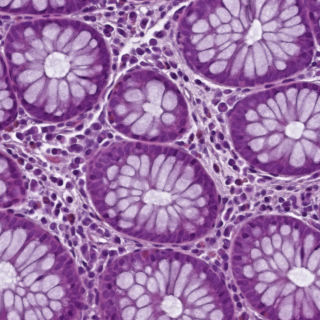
Colonic mucosa, H&E; the field is about 0.3 mm wide.
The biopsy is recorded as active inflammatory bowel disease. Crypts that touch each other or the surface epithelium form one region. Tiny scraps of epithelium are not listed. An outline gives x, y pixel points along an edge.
Epithelium:
0,0 2,13 36,17 16,24 0,50 0,132 16,121 20,105 53,124 91,110 105,93 111,54 95,28 65,16 94,0; excluding 51,55 62,54 68,61 69,68 63,76 55,77 49,76 47,74 46,64 48,58
132,70 117,82 107,108 115,128 132,141 115,143 92,161 89,194 103,219 126,236 167,245 195,241 214,227 221,201 201,163 167,145 189,129 186,99 161,73
177,31 182,56 196,73 249,88 310,63 319,44 319,0 197,0
316,83 282,85 251,94 236,105 229,121 230,136 249,164 286,178 319,171
0,150 0,265 9,264 15,279 0,287 0,319 77,319 85,293 66,248 32,220 3,210 27,189 18,165
100,279 103,319 236,319 224,281 180,252 137,250 113,261
250,220 233,241 232,273 249,304 267,319 319,319 319,232 285,215
Epithelium makes up about 65% of the tissue, in 7 regions, 6 cut by the border.